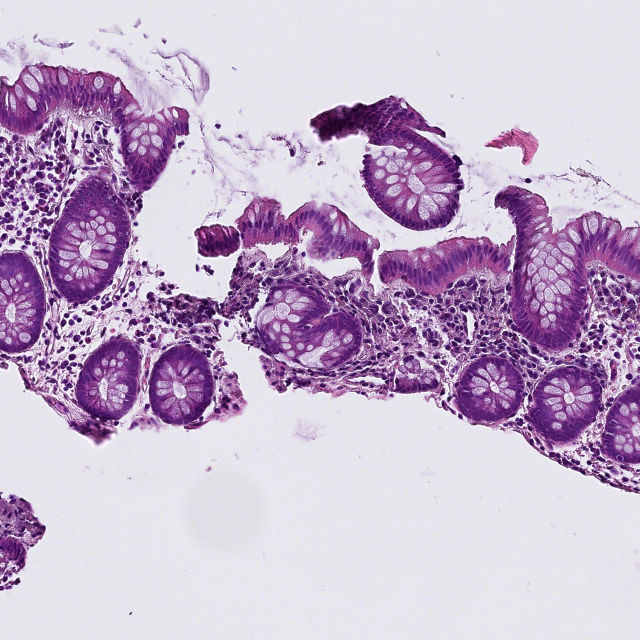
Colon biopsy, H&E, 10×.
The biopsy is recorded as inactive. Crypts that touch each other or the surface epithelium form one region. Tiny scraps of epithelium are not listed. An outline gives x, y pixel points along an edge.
Epithelium:
0,79 4,127 26,135 55,112 103,118 113,125 132,183 141,190 160,177 177,138 190,128 186,110 174,106 148,114 120,78 102,71 38,63 26,66 12,84
311,120 323,142 352,134 368,139 361,176 370,197 388,217 418,232 445,226 455,217 465,186 459,164 420,134 442,131 429,125 402,96 390,94 369,105 358,103 351,112 323,112
0,255 0,349 17,354 39,339 47,298 30,258 23,252
97,175 85,179 72,194 49,242 48,265 53,281 71,302 83,303 104,291 130,243 131,225 124,206 108,181
639,281 639,226 623,227 618,220 592,211 558,229 545,202 517,186 507,187 495,198 515,226 516,239 508,243 461,236 430,247 384,251 375,260 380,243 336,207 311,202 285,215 277,201 258,195 231,225 203,226 196,232 198,251 208,258 258,244 297,245 311,232 305,244 312,258 323,262 355,258 367,280 376,270 387,285 406,284 430,293 470,274 509,278 511,313 519,332 555,352 566,349 580,333 590,265 601,262
124,338 111,339 86,361 76,384 79,406 105,423 125,416 139,392 142,361 137,348
188,345 164,353 153,367 149,381 153,412 164,422 178,427 201,417 211,404 216,389 206,358
273,286 252,330 253,337 267,353 325,377 359,352 363,332 352,315 340,313 325,318 327,304 314,287 295,281
407,356 398,368 395,388 402,394 430,392 436,389 438,381 434,372 424,368 414,357
502,357 480,358 466,369 457,383 458,409 479,424 510,418 524,401 524,379 516,367
577,367 561,367 548,373 534,392 530,420 545,439 560,447 583,434 595,420 603,401 603,390 596,376
639,385 616,400 602,436 604,453 624,465 639,463
15,538 0,540 0,585 23,570 26,565 27,550
Epithelium makes up about 50% of the tissue, in 13 regions, 5 cut by the border.